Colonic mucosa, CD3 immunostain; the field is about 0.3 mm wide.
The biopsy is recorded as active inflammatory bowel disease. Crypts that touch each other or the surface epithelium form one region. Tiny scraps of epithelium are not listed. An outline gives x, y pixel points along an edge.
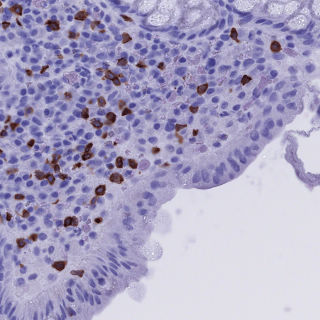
Epithelium:
307,93 299,84 288,83 277,102 258,111 253,122 224,146 194,159 164,162 139,177 112,206 99,240 82,263 34,295 17,290 13,271 21,250 0,221 0,319 93,319 118,295 149,275 148,246 162,208 179,190 208,191 244,175 303,113
0,46 0,98 6,101 13,95 13,83
105,0 143,30 178,42 204,39 238,23 263,27 319,52 319,0
Epithelium makes up about 30% of the tissue, in 3 regions, 3 cut by the border.